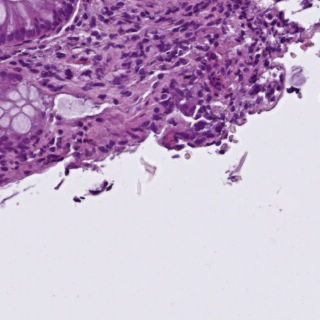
Colon biopsy, H&E, 10×.
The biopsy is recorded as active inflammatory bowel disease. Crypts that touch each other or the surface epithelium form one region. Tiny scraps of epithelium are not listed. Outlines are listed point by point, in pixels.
Epithelium makes up about 15% of the tissue, in 2 regions, 2 cut by the border.
Epithelium:
(0, 67) (0, 150) (22, 158) (43, 137) (49, 112) (64, 86) (20, 68)
(0, 47) (55, 32) (71, 18) (78, 0) (0, 0)